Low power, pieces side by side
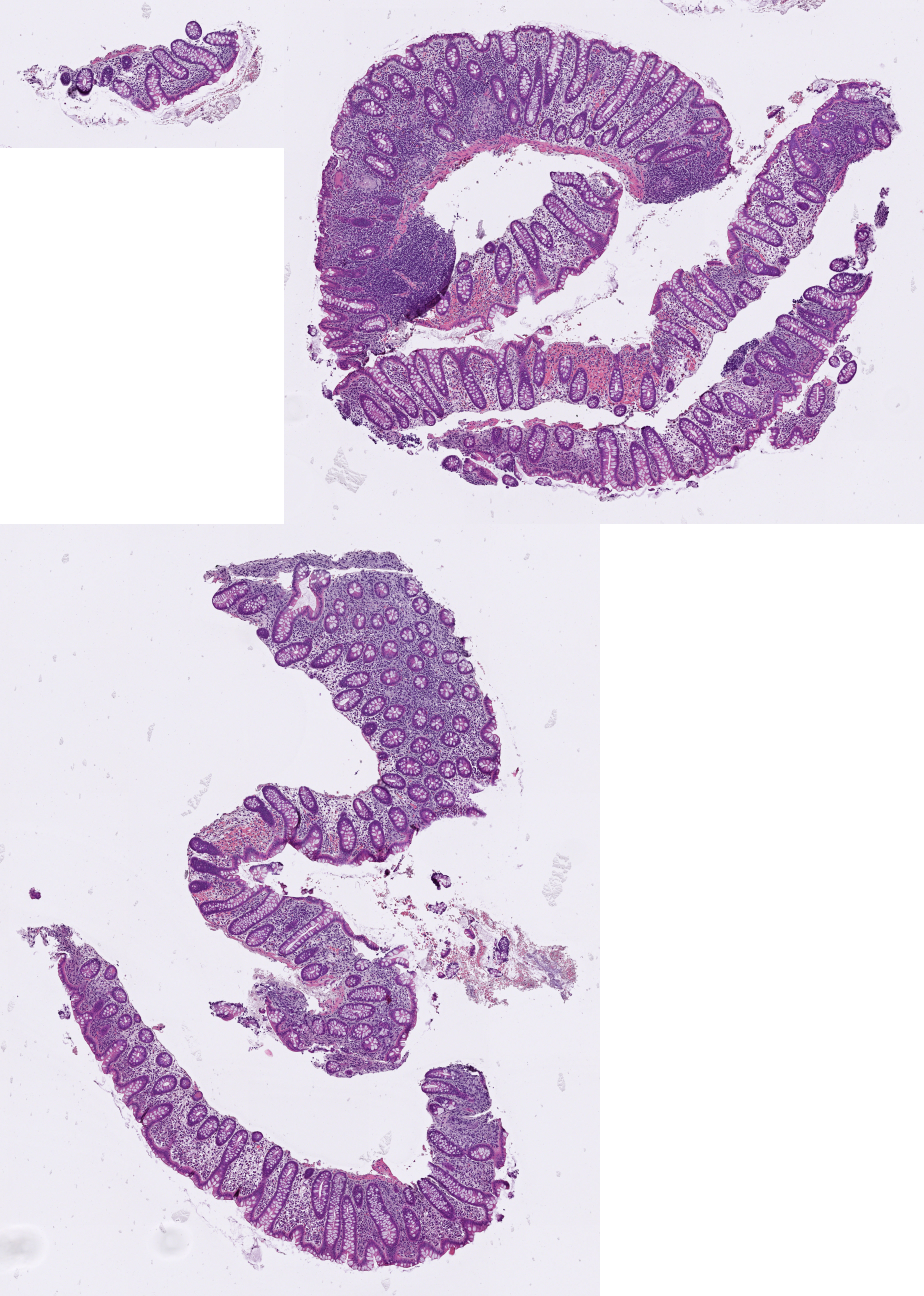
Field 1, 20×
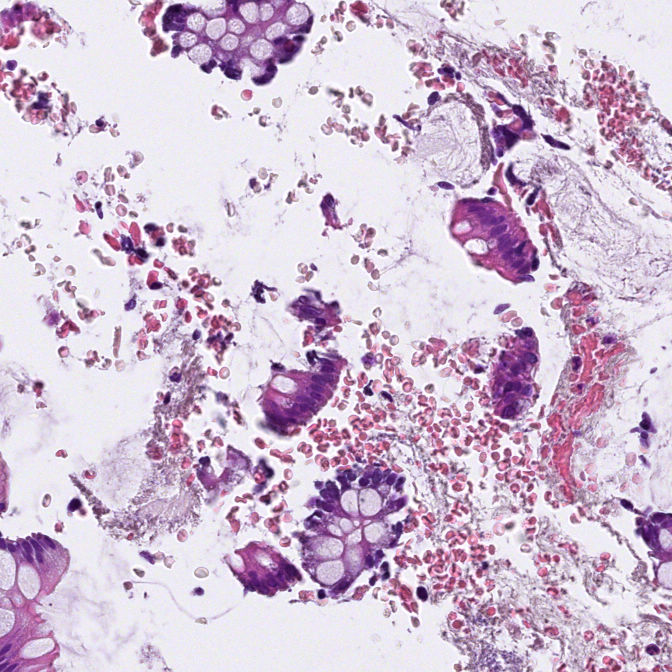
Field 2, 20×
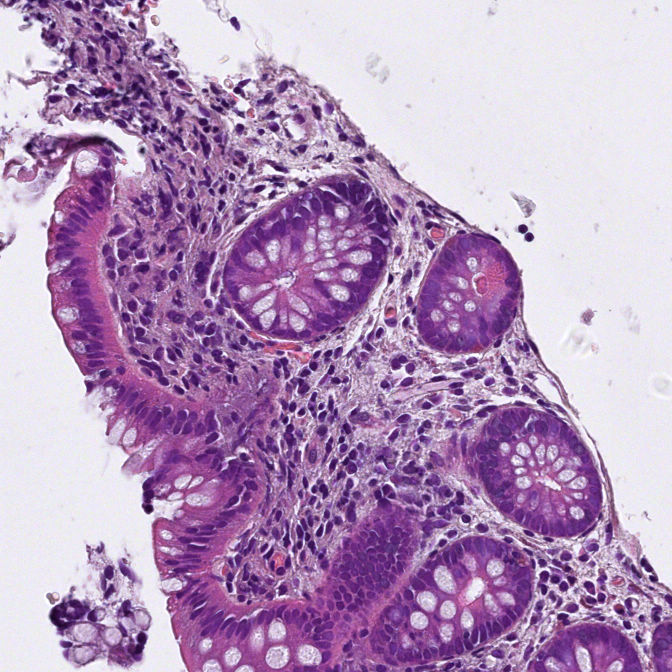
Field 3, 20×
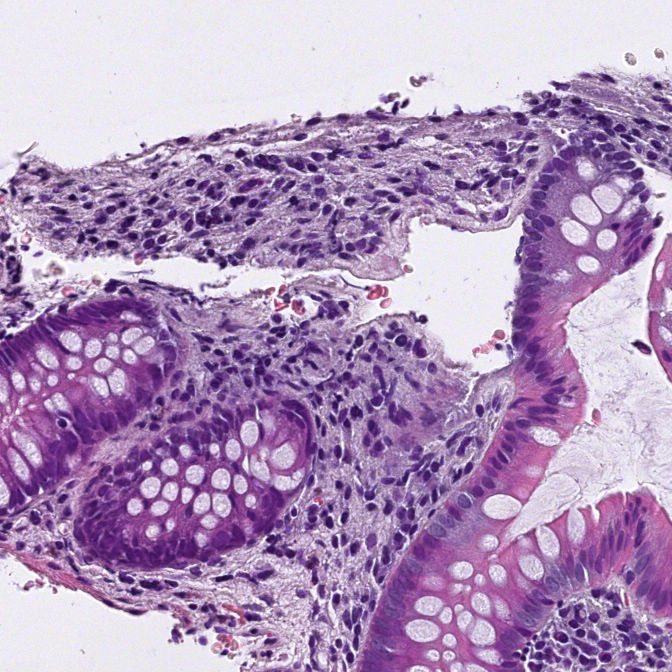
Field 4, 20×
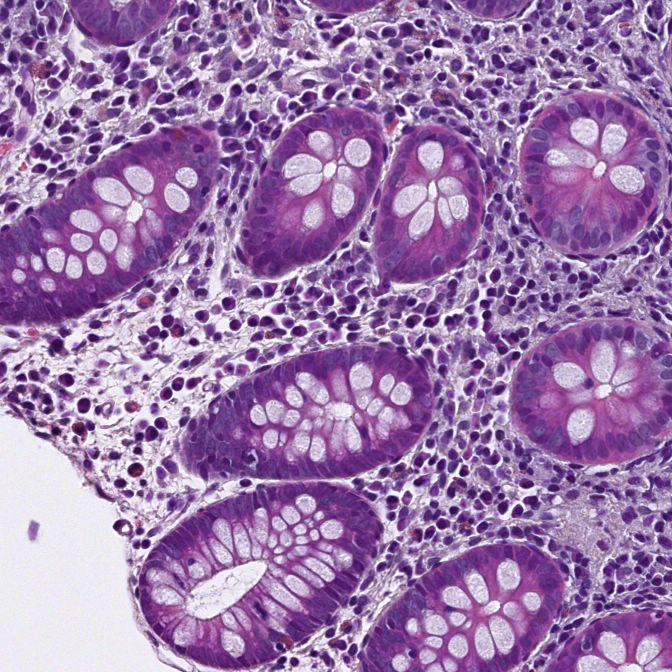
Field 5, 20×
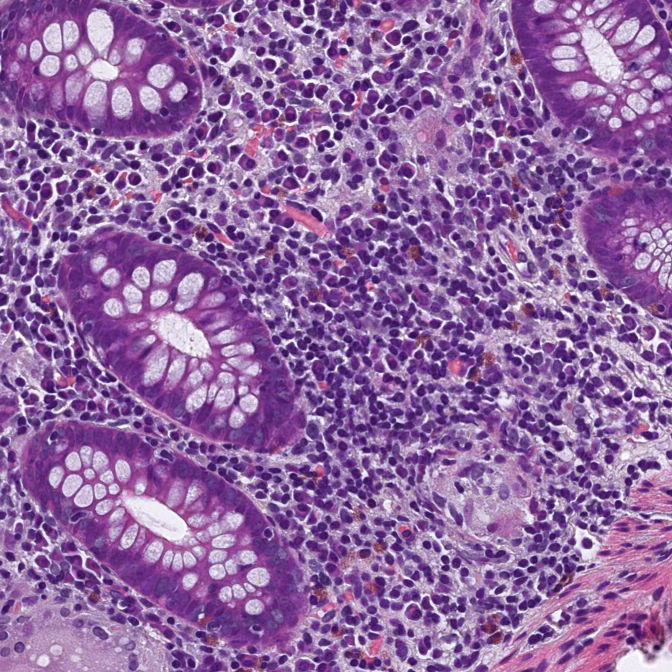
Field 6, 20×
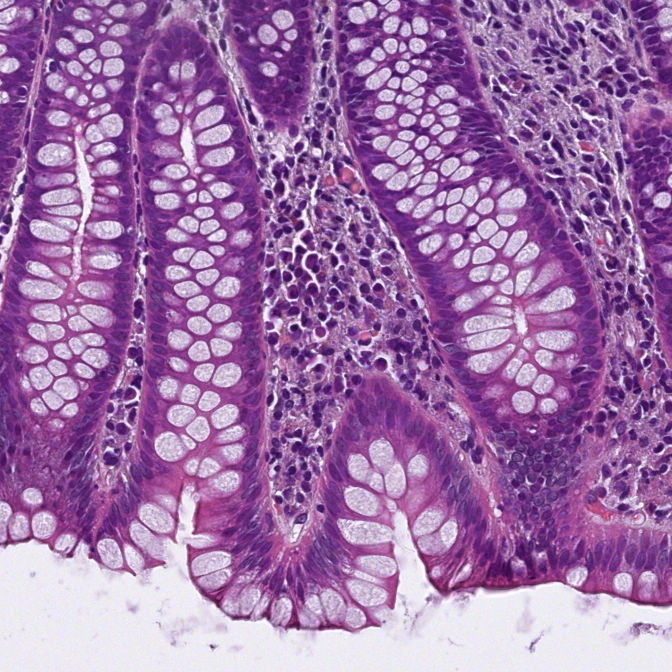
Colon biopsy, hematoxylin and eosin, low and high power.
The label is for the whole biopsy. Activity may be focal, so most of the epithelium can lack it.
Inactive: the epithelium is free of neutrophils.